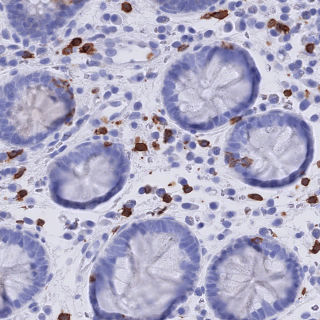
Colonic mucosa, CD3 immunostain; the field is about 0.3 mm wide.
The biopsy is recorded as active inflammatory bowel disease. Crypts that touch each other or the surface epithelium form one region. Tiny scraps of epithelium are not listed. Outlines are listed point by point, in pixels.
Epithelium makes up about 45% of the tissue, in 9 regions, 6 cut by the border.
Epithelium:
64,80 45,71 33,71 2,86 0,138 12,146 32,147 69,123 75,114 75,97
2,0 10,24 16,32 32,39 52,35 89,1
151,0 163,10 181,15 201,12 220,0
244,49 233,44 206,46 172,65 163,77 161,95 175,123 191,132 209,132 252,106 261,75
279,110 237,125 225,144 225,161 250,186 277,190 292,185 314,158 315,140 309,125
0,227 0,319 35,300 51,279 44,246 31,234
122,147 108,142 85,144 53,163 49,188 56,203 72,210 89,210 116,195 130,171
188,227 165,217 133,223 120,233 89,279 92,318 171,316 192,293 202,269 201,245
228,245 212,262 206,279 207,300 217,317 268,319 289,308 303,281 293,252 262,237 242,237